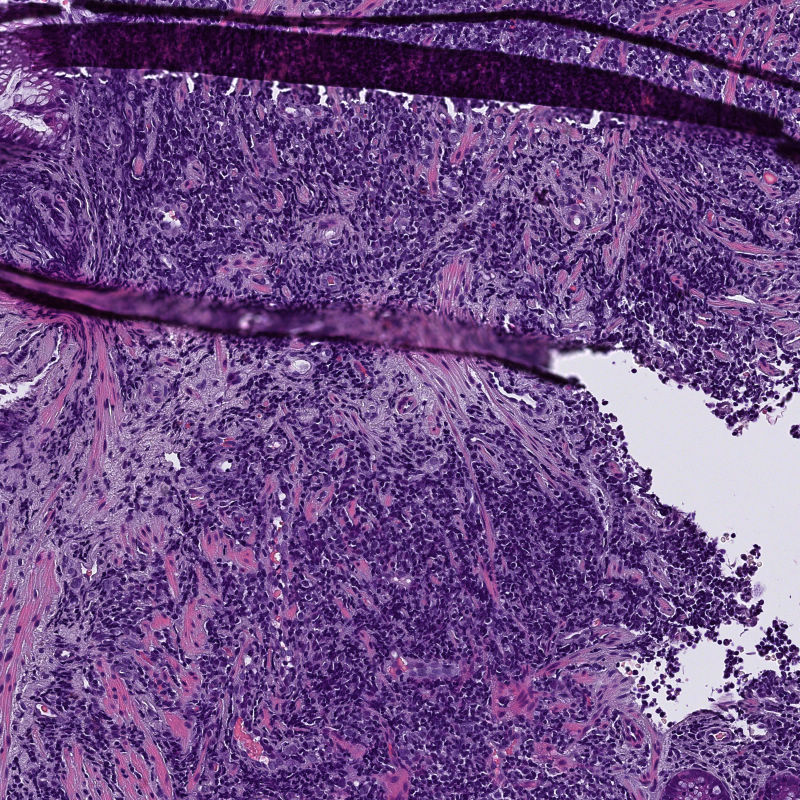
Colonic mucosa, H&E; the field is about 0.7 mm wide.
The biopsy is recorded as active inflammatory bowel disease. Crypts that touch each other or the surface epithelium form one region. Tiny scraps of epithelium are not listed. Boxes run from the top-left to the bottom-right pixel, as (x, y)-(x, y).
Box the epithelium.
(0, 17)-(77, 155)
(660, 769)-(731, 799)
(755, 775)-(799, 799)
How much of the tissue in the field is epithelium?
Under 5%.